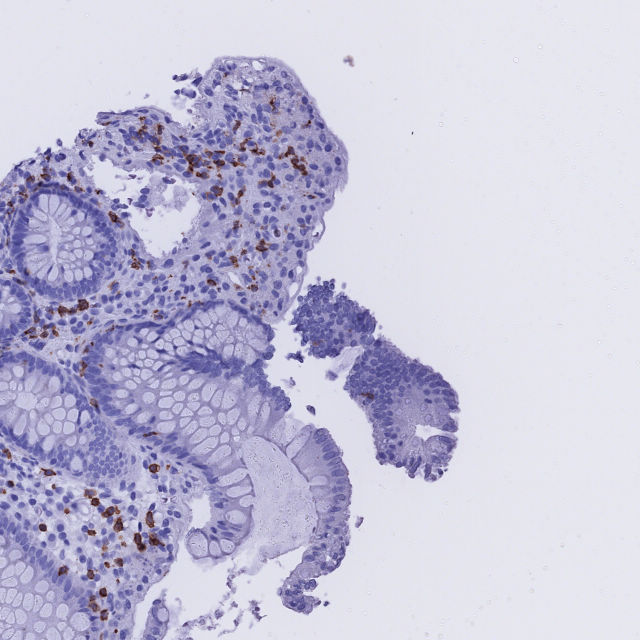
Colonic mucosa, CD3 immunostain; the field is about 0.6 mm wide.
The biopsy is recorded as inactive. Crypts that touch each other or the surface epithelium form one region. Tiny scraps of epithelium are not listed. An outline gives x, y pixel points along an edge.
Epithelium:
62,184 37,187 12,226 9,252 25,286 0,277 0,341 32,324 30,289 51,302 81,300 102,291 120,259 119,234 107,213
0,352 0,435 87,486 118,487 141,474 136,440 199,477 209,518 184,541 196,563 222,563 251,538 252,458 279,453 306,487 312,521 279,595 298,614 321,605 312,594 318,579 341,566 351,543 350,470 328,429 289,420 292,401 266,371 276,331 262,316 218,297 164,321 109,327 80,361 87,394 52,361
307,286 294,307 292,331 318,358 357,352 346,388 371,425 377,462 427,483 441,479 459,441 456,389 382,335 372,312 329,282
0,507 0,639 100,639 104,617 95,592
163,592 152,602 138,639 164,639 173,627 175,635 172,639 194,639 191,632 195,627 198,628 198,625 187,619 174,628 177,615 167,603 167,594
Epithelium makes up about 50% of the tissue, in 5 regions, 4 cut by the border.